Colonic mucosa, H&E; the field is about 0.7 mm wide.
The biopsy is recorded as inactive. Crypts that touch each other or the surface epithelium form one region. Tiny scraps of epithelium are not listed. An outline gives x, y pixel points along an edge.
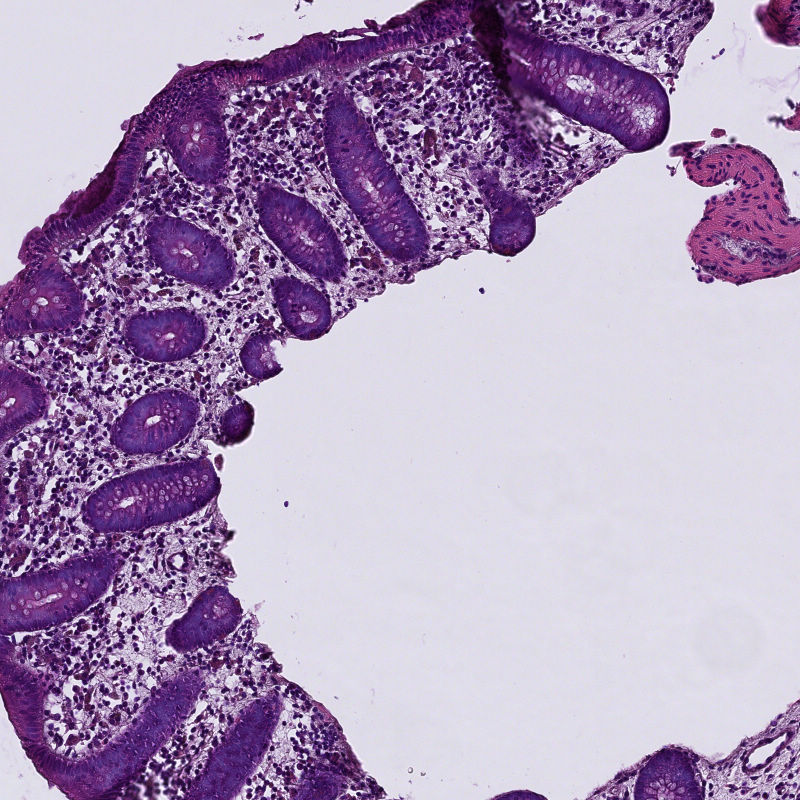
Epithelium makes up about 40% of the tissue, in 18 regions, 5 cut by the border.
Epithelium:
538,0 429,0 379,28 373,20 365,20 366,28 319,32 262,57 204,62 177,74 129,122 111,160 87,189 73,194 27,235 20,249 24,266 16,287 0,293 0,527 8,494 1,448 39,421 50,407 37,380 7,360 7,345 27,334 58,333 79,323 84,297 66,272 61,254 124,205 151,152 165,147 185,176 214,185 228,170 231,152 224,110 234,92 309,71 350,72 383,57 452,38 481,9 508,9
337,94 323,112 323,137 339,192 385,255 413,261 429,247 424,221 360,110
504,26 501,41 512,88 612,136 629,152 648,151 664,141 671,106 652,75 614,57
146,228 145,245 166,274 208,290 222,289 234,279 237,266 231,251 207,230 171,216 154,219
267,186 257,203 259,222 267,236 294,265 312,277 338,283 346,274 348,259 330,222 306,199 280,187
484,171 477,175 476,182 491,210 489,243 499,254 516,255 535,238 535,216 519,196 503,186 496,172
514,129 507,136 511,154 518,161 525,161 534,156 537,147 525,131
207,325 199,315 182,307 139,311 126,321 124,337 145,359 172,363 192,357 203,346
277,332 258,332 253,334 240,351 243,368 258,380 263,381 275,377 281,371 282,367 272,344 274,341 280,340 281,337
279,278 272,287 272,294 286,329 304,341 323,336 333,321 332,307 325,296 314,286 293,276
220,479 203,458 144,468 101,485 83,516 90,527 107,534 169,525 202,510 219,494
197,403 190,394 176,389 149,393 126,408 111,430 111,440 132,456 165,451 192,432 199,418
246,404 232,407 222,417 221,431 232,443 238,443 247,437 253,426 254,415 251,408
0,570 0,693 27,756 70,799 138,799 136,779 195,707 201,677 187,671 166,681 103,750 67,757 49,743 45,687 37,674 17,661 16,635 79,616 106,593 121,568 120,559 110,550 20,576
224,586 213,586 202,592 187,612 168,629 166,640 178,652 206,647 235,630 243,610
277,695 259,698 239,713 181,799 234,799 262,762 284,707
634,788 634,799 705,799 691,759 678,747 668,747 653,755 641,769
341,786 335,774 314,772 291,792 290,799 336,799